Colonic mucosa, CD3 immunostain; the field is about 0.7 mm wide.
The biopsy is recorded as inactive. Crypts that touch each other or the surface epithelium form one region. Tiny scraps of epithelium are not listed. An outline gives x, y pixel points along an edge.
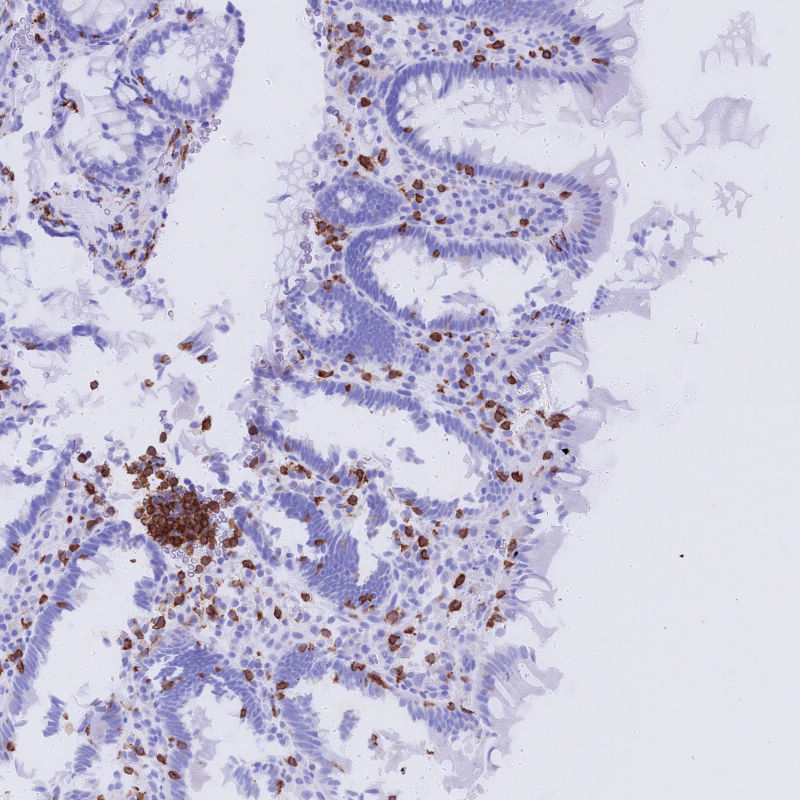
Epithelium:
239,11 229,3 220,16 206,15 195,22 176,19 154,28 133,45 128,66 114,69 105,96 108,108 94,118 100,138 116,144 123,160 112,153 98,156 85,138 63,141 69,117 84,113 78,92 63,82 53,103 53,121 43,135 61,164 93,183 138,183 168,142 158,109 202,121 229,99 234,63 246,40; excluding 208,58 208,61 204,65 197,67 191,77 180,74 177,78 177,84 175,87 171,87 168,83 165,84 164,88 160,85 155,87 153,81 156,76 149,77 145,74 145,71 150,68 150,66 145,63 147,58 151,57 159,59 180,40 182,41 183,49 178,53 180,58 187,61 194,58 196,64 201,55
45,0 49,14 65,37 96,52 101,52 130,26 143,21 149,9 148,0 109,0 122,9 110,17 107,27 102,28 99,22 107,16 97,9 83,16 83,5 68,10 64,6 67,0
355,0 382,18 456,17 506,29 553,30 585,51 587,62 569,67 479,58 418,62 394,78 385,101 386,120 397,142 428,164 470,177 555,192 562,203 570,205 571,218 551,237 533,244 443,239 421,225 383,227 399,212 402,198 359,174 347,174 316,198 315,213 333,228 366,228 345,251 347,274 396,319 431,333 487,331 497,326 497,315 474,294 458,293 444,301 459,304 460,310 451,307 427,320 417,298 398,305 389,285 379,281 375,264 387,261 399,249 407,254 414,250 429,263 457,264 465,272 480,272 495,258 509,260 526,271 535,250 544,257 550,277 527,294 544,300 536,313 551,332 514,364 505,378 508,392 523,410 530,410 544,388 550,395 551,369 566,364 585,375 587,397 564,408 557,400 547,402 543,415 551,449 546,464 528,481 480,431 449,411 431,411 419,394 354,381 306,378 298,374 282,349 262,354 251,365 252,379 235,395 232,406 256,441 297,458 332,485 361,489 368,509 364,524 368,531 390,518 384,491 423,521 465,525 478,521 483,527 513,527 505,549 505,581 498,593 494,621 506,624 526,617 543,646 557,628 541,624 529,608 535,600 554,607 557,590 547,572 567,535 562,522 572,512 586,514 591,508 581,492 592,475 580,467 581,447 607,424 607,413 623,404 607,388 595,386 593,376 586,372 590,349 583,324 587,318 595,320 621,311 649,319 650,293 680,275 691,255 687,242 679,248 671,242 674,220 679,218 690,228 700,221 693,211 679,213 676,208 671,212 657,204 631,225 628,240 634,246 623,256 624,269 630,272 637,259 646,261 650,269 639,272 634,281 650,286 610,289 602,284 589,311 576,312 564,304 577,293 573,283 593,271 589,263 597,262 610,249 615,201 621,188 611,149 599,156 595,151 567,171 552,173 507,158 494,162 495,149 483,150 476,139 469,145 461,138 455,151 454,140 446,136 434,149 430,139 423,137 428,127 414,126 412,120 428,96 436,102 466,83 473,88 481,83 491,98 485,100 480,92 460,105 482,104 488,107 488,114 482,119 466,119 464,126 495,130 511,123 517,129 520,123 511,123 506,116 513,103 520,106 522,114 538,115 542,112 533,104 540,103 539,97 557,94 568,84 577,108 572,109 570,103 562,105 557,116 560,121 581,127 586,122 598,129 606,128 611,120 617,127 628,121 635,128 626,136 641,135 641,116 647,108 645,95 632,89 631,67 639,37 627,9 644,0 631,0 624,6 625,13 606,26 599,24 603,13 591,18 583,11 590,0; excluding 551,495 557,505 554,510 557,515 556,518 559,524 552,524 551,530 549,532 543,531 536,537 532,538 531,535 542,523 542,520 539,516 541,514 547,513 547,511 542,506 542,496; excluding 281,387 289,387 301,399 318,391 327,398 343,397 344,407 364,407 370,414 406,411 418,433 427,430 433,420 446,436 452,435 466,446 466,477 474,474 480,479 474,493 451,500 420,496 409,487 394,484 390,460 375,453 362,456 351,449 346,454 350,463 341,463 340,448 331,445 324,458 308,437 284,432 282,422 291,423 298,417 295,409 285,408 280,400
29,234 20,230 14,232 0,232 0,270 4,269 1,258 2,251 5,248 13,247 22,251 30,247 32,241
338,132 330,131 319,133 311,143 312,151 321,158 336,158 345,151 346,145 343,137
123,344 119,333 105,331 96,323 100,317 106,320 108,318 103,313 95,313 93,311 95,308 101,309 99,301 93,297 94,294 90,287 77,279 77,289 75,291 60,286 39,296 39,300 45,307 50,306 51,300 55,297 60,298 59,304 62,306 67,300 71,303 74,313 74,325 69,331 58,333 44,332 42,330 46,326 44,324 13,326 10,329 17,343 28,351 57,354 63,360 66,360 71,354 72,346 75,344 77,338 88,337 101,352 104,352 106,348 117,349
182,375 173,377 168,382 170,398 176,402 178,420 189,419 199,402 196,384
208,320 200,329 187,336 178,345 180,350 191,355 202,365 214,362 219,358 212,344 214,340 213,331 218,330 219,326
275,302 298,341 347,363 383,369 400,365 417,375 425,372 426,354 406,340 385,314 343,286 300,278
80,437 72,437 62,446 54,446 45,435 32,440 32,448 25,460 29,467 32,468 41,461 46,451 53,452 52,467 48,470 45,479 43,478 45,467 39,471 26,473 21,465 10,467 3,462 0,464 0,485 22,484 33,488 43,483 43,491 34,494 24,503 23,509 15,518 0,527 0,538 4,544 0,547 0,573 20,553 25,539 39,523 50,516 64,487 72,460 82,447 83,440
33,414 30,411 23,412 16,416 12,416 0,422 0,439 2,437 8,436 12,432 15,432 17,434 17,439 19,440 22,437 20,429 26,423 29,425 33,424 34,422
204,446 201,462 210,472 217,476 217,481 221,486 226,487 230,482 229,457 225,452 217,448
235,508 236,527 270,567 282,567 295,574 309,593 334,608 368,620 381,614 393,592 391,564 379,555 376,567 360,584 359,541 341,524 334,523 315,500 299,492 279,489 266,503 269,509 283,512 287,519 305,525 307,540 296,548 297,556 289,546 274,544 282,530 266,523 260,508 241,504
127,521 109,523 73,555 38,617 25,655 17,666 0,717 0,766 12,762 20,777 25,778 27,774 23,765 13,757 17,747 16,729 27,723 23,717 39,701 33,684 39,677 40,667 47,662 53,624 62,620 64,611 73,612 86,600 91,588 81,578 93,579 95,574 110,571 108,564 111,561 100,551 101,548 111,551 118,548 122,552 132,550 134,553 143,549 152,575 143,575 134,583 132,600 142,611 150,612 153,608 158,586 167,568 166,560 156,543 143,533 133,533 132,525
184,626 167,632 153,652 163,663 156,713 170,744 165,799 191,799 187,790 199,791 211,779 205,768 214,758 220,741 207,738 203,730 211,727 212,721 206,716 206,708 199,705 183,711 206,686 211,687 210,693 218,704 224,698 238,699 240,707 236,716 241,724 247,724 253,736 260,739 269,734 268,715 249,676
53,694 48,697 50,706 43,716 45,726 41,732 44,737 58,734 68,716 65,709 66,703
115,697 96,699 90,704 80,726 85,741 77,747 73,760 60,774 63,781 73,785 73,780 81,777 84,780 83,788 74,787 55,793 53,799 106,799 99,788 95,773 89,770 94,762 101,762 102,746 116,745 123,734 123,710
220,769 224,775 222,783 224,785 232,781 235,784 237,793 246,799 251,797 254,799 259,798 260,788 258,780 262,776 267,777 265,781 266,789 274,798 282,794 289,782 273,758 248,764 242,759 230,756 228,761
273,684 281,716 293,743 308,759 328,799 398,799 395,793 382,790 384,781 371,783 362,792 346,788 342,798 338,798 341,781 333,776 350,774 352,761 329,747 326,738 329,730 319,727 320,713 313,707 313,694 292,693 301,681 315,685 328,675 333,684 347,691 357,689 363,697 383,701 387,694 393,696 414,723 422,721 426,727 429,744 433,745 425,751 439,764 444,760 451,763 453,773 442,780 450,789 469,783 484,773 495,773 500,766 492,761 491,755 495,750 502,756 511,752 509,731 523,719 517,711 525,704 525,698 543,695 547,689 554,691 563,673 554,667 541,670 536,664 532,647 509,644 484,657 471,708 454,702 435,704 398,690 379,673 356,662 346,663 329,657 316,646 302,642 277,661
352,708 343,713 342,720 337,727 338,737 343,743 352,737 352,731 360,720 360,717
367,740 367,748 374,752 371,758 372,760 383,760 385,756 388,758 384,769 386,772 389,772 401,761 413,754 418,754 420,751 418,748 401,740 396,732 389,732 386,730 373,732
Epithelium makes up about 50% of the tissue, in 21 regions, 10 cut by the border.